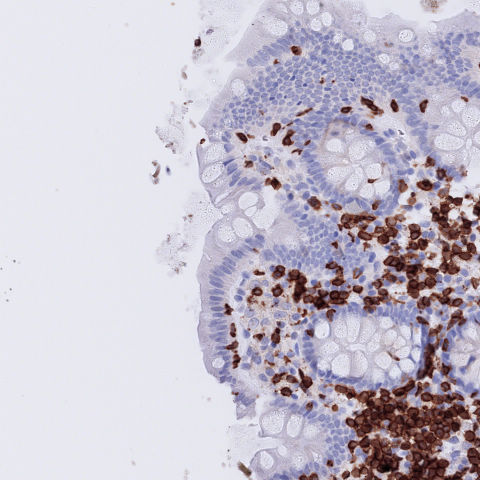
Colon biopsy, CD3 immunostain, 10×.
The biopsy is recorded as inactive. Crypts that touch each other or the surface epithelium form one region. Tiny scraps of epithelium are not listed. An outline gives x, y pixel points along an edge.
Epithelium makes up about 60% of the tissue, in 3 regions, 2 cut by the border.
Epithelium:
(473, 10) (435, 21) (430, 31) (392, 13) (370, 17) (349, 1) (267, 0) (229, 55) (236, 69) (200, 121) (205, 135) (195, 147) (198, 178) (222, 216) (205, 235) (197, 268) (196, 333) (207, 373) (230, 388) (236, 418) (257, 416) (258, 437) (276, 442) (250, 460) (256, 479) (329, 478) (352, 460) (356, 439) (338, 412) (276, 392) (257, 413) (260, 394) (243, 374) (233, 290) (255, 263) (338, 276) (366, 255) (286, 185) (255, 174) (239, 149) (272, 130) (333, 208) (390, 216) (409, 190) (409, 172) (357, 111) (382, 100) (439, 177) (461, 183) (472, 156) (479, 160); excluding (266, 187) (270, 187) (276, 192) (274, 197) (277, 205) (274, 221) (268, 229) (258, 228) (254, 223) (256, 214) (265, 206) (264, 189)
(301, 334) (310, 373) (328, 385) (392, 389) (429, 371) (436, 342) (432, 318) (400, 300) (337, 303) (313, 314)
(479, 309) (453, 321) (439, 347) (441, 377) (472, 399) (479, 399)